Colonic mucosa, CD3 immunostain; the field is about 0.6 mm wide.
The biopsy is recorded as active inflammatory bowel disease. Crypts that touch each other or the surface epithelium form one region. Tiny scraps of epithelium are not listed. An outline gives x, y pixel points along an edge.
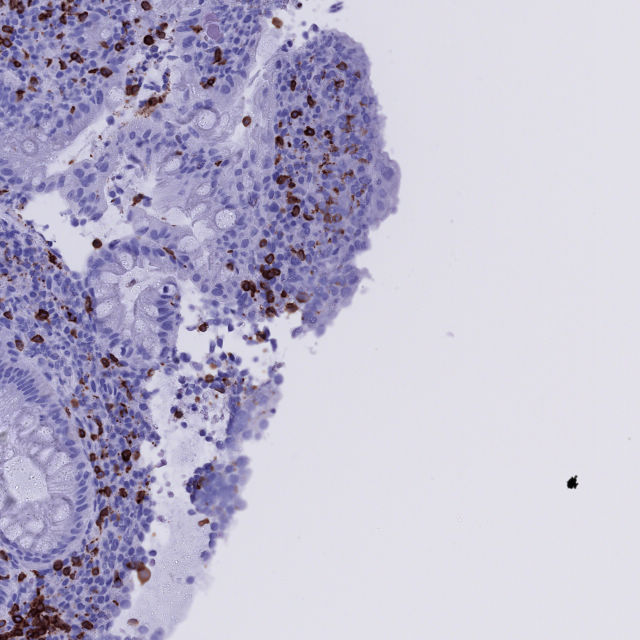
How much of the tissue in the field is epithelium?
About 35%.
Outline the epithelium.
208,0 173,0 176,76 163,103 147,119 95,140 63,169 61,156 121,103 123,74 111,72 70,107 35,102 0,77 0,177 11,188 57,194 98,224 114,178 153,181 157,212 140,208 130,236 94,253 80,288 91,331 135,363 163,362 174,350 185,284 222,303 239,299 247,285 234,253 249,231 247,209 274,166 280,129 273,82 295,43 285,40 259,67 262,43 254,38 224,78 206,86 196,49
96,12 81,23 73,32 73,37 88,56 103,58 122,39 123,28 118,19
381,150 372,159 376,170 370,185 372,200 360,218 359,234 347,247 340,262 322,272 309,289 308,303 299,321 319,336 326,333 342,310 366,287 364,280 375,281 370,269 360,266 358,259 373,248 371,234 377,232 395,210 399,190 399,169
0,354 0,539 25,561 42,564 73,551 85,533 91,474 50,384 33,366
0,550 0,618 12,589 12,577 8,568 8,558